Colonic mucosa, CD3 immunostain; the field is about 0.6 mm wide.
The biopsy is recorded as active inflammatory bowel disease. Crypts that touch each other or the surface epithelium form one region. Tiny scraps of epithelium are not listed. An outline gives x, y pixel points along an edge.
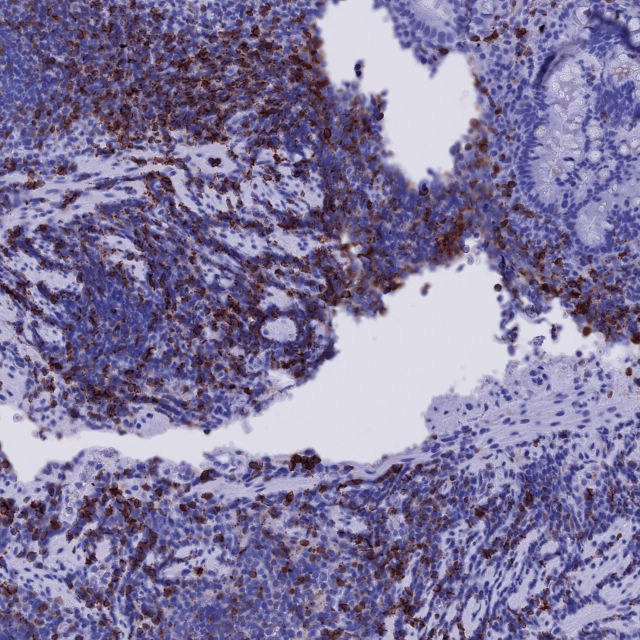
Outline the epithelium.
(393, 5) (414, 33) (434, 47) (447, 47) (472, 23) (491, 20) (506, 0) (393, 0)
(574, 0) (518, 111) (519, 187) (585, 256) (639, 250) (639, 13)
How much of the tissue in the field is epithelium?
About 10%.